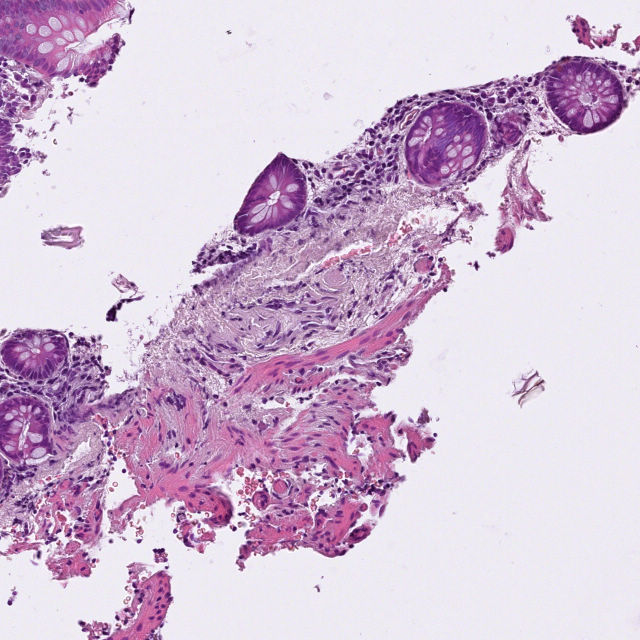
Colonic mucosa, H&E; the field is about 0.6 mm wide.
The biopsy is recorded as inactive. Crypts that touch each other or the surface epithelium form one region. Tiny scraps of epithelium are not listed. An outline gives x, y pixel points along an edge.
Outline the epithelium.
(2, 117) (0, 117) (0, 186) (18, 174) (24, 165) (28, 166) (33, 157) (29, 148) (19, 148) (12, 144) (14, 138) (12, 127)
(0, 0) (0, 54) (49, 79) (98, 79) (119, 51) (116, 37) (87, 52) (79, 47) (125, 0)
(469, 106) (441, 102) (418, 116) (404, 144) (406, 170) (415, 181) (430, 187) (450, 184) (474, 168) (486, 149) (488, 131) (482, 117)
(562, 59) (545, 78) (546, 100) (555, 115) (581, 135) (599, 132) (613, 124) (627, 102) (618, 77) (596, 61)
(288, 157) (278, 156) (251, 186) (235, 219) (241, 235) (253, 238) (279, 229) (301, 214) (308, 198) (307, 180)
(17, 331) (3, 345) (2, 357) (7, 366) (19, 376) (32, 381) (44, 380) (66, 360) (69, 345) (66, 338) (57, 331)
(14, 397) (0, 405) (1, 452) (22, 468) (49, 462) (56, 443) (48, 408) (33, 397)
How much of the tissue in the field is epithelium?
About 15%.